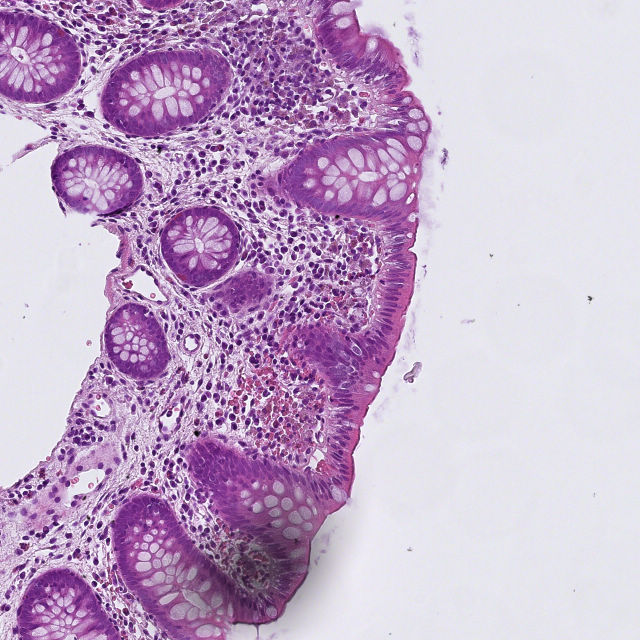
Colonic mucosa, H&E; the field is about 0.6 mm wide.
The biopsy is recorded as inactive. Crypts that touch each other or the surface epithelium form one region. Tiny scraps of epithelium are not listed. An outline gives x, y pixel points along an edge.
Epithelium:
0,10 0,94 41,104 71,90 82,69 74,39 36,15
231,69 209,49 145,53 112,74 101,110 124,133 162,135 205,117 228,90
350,0 270,0 312,14 331,59 373,95 377,127 317,142 259,183 271,196 376,225 383,266 373,319 360,334 308,325 293,340 295,352 317,366 330,390 323,458 314,468 249,458 213,439 199,442 188,458 191,476 212,494 225,522 266,554 260,587 240,587 194,544 164,500 141,494 118,513 112,529 120,572 172,639 228,639 234,626 266,625 285,613 308,575 318,531 351,495 361,427 405,326 415,288 419,187 433,126 408,89 399,51 362,28
55,160 51,167 53,188 78,212 115,217 128,211 143,193 144,178 139,166 116,149 80,145
213,206 197,206 180,212 167,223 160,237 161,250 171,270 196,287 209,285 224,276 242,247 233,220
130,303 120,307 105,322 103,337 107,355 125,375 150,380 165,370 171,358 165,333 153,313 143,305
269,279 256,271 240,273 227,285 222,296 235,310 254,305 269,293 271,288
21,600 19,639 121,639 92,588 70,569 47,571
Epithelium makes up about 40% of the tissue, in 8 regions, 3 cut by the border.